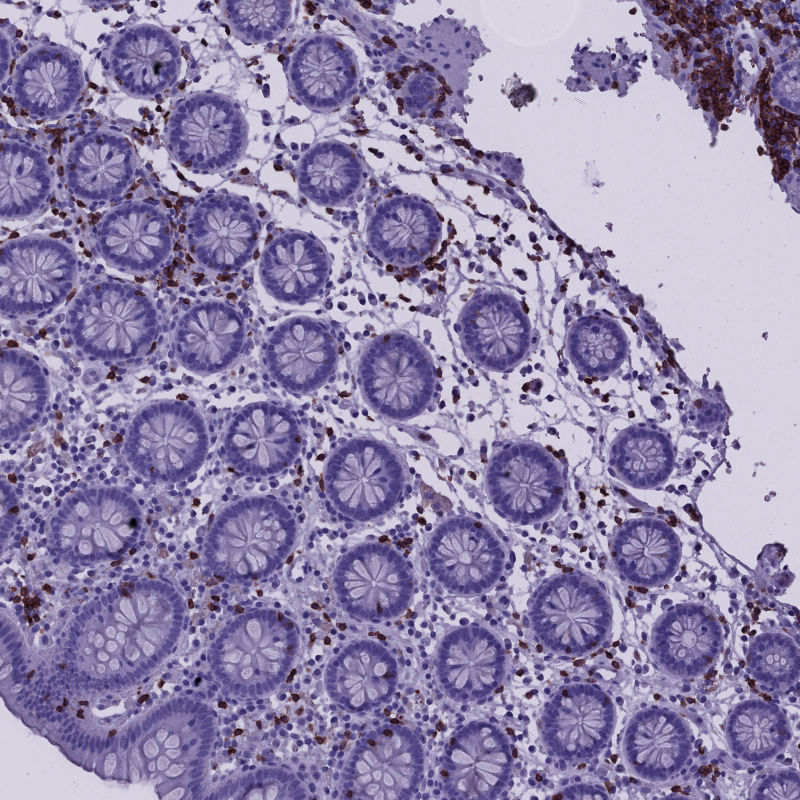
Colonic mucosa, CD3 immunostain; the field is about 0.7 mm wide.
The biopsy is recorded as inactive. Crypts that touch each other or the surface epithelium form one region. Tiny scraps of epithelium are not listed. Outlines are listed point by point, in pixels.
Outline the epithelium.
(44, 48) (22, 62) (15, 76) (14, 92) (25, 111) (43, 119) (54, 119) (69, 111) (83, 87) (82, 68) (68, 52)
(151, 25) (140, 25) (126, 31) (119, 37) (110, 55) (114, 80) (123, 91) (134, 97) (148, 97) (162, 91) (177, 77) (180, 69) (179, 50) (173, 37)
(198, 94) (176, 107) (168, 126) (168, 148) (185, 168) (209, 173) (240, 158) (247, 144) (247, 125) (240, 110) (218, 94)
(224, 2) (224, 14) (234, 31) (254, 42) (267, 41) (277, 36) (286, 27) (291, 16) (291, 0)
(323, 32) (306, 41) (296, 52) (290, 80) (294, 92) (306, 105) (327, 112) (350, 98) (358, 79) (358, 65) (348, 46)
(421, 73) (407, 84) (402, 93) (402, 103) (410, 112) (423, 111) (437, 94) (437, 87) (434, 81)
(794, 60) (776, 71) (771, 79) (770, 89) (780, 106) (799, 113) (799, 60)
(74, 253) (61, 242) (42, 236) (2, 247) (0, 312) (31, 315) (61, 303) (76, 278)
(0, 142) (0, 218) (23, 219) (37, 211) (48, 195) (48, 167) (43, 156) (29, 147)
(122, 137) (98, 133) (74, 145) (68, 158) (67, 180) (78, 196) (86, 200) (107, 200) (128, 185) (135, 155) (130, 143)
(136, 203) (105, 218) (97, 233) (97, 244) (102, 258) (111, 266) (142, 273) (154, 270) (164, 261) (171, 247) (171, 231) (164, 214) (151, 205)
(221, 195) (204, 202) (194, 212) (189, 246) (199, 263) (210, 270) (229, 273) (249, 260) (258, 242) (259, 227) (243, 200)
(291, 231) (269, 244) (263, 253) (259, 274) (270, 295) (283, 302) (299, 304) (323, 291) (330, 274) (331, 260) (323, 242) (304, 232)
(321, 142) (303, 157) (298, 169) (298, 184) (314, 202) (321, 205) (340, 205) (360, 187) (362, 163) (358, 155) (339, 141)
(418, 198) (403, 196) (388, 200) (377, 208) (368, 222) (368, 241) (389, 266) (417, 262) (430, 254) (439, 241) (439, 217) (433, 208)
(0, 349) (0, 441) (9, 441) (38, 423) (49, 387) (42, 368) (29, 354)
(85, 288) (68, 313) (72, 335) (84, 352) (101, 360) (128, 360) (151, 344) (157, 333) (157, 314) (142, 291) (116, 282)
(219, 301) (195, 306) (178, 324) (175, 334) (177, 357) (186, 368) (197, 374) (211, 375) (227, 369) (243, 348) (245, 327) (234, 309)
(295, 317) (281, 324) (272, 334) (265, 349) (265, 360) (278, 383) (291, 391) (307, 393) (326, 383) (334, 374) (337, 347) (325, 320)
(393, 331) (366, 345) (357, 371) (370, 407) (384, 417) (404, 420) (426, 408) (438, 380) (425, 348) (411, 336)
(495, 291) (470, 301) (460, 313) (458, 328) (468, 355) (487, 369) (501, 371) (515, 366) (526, 354) (531, 324) (513, 296)
(594, 314) (584, 317) (571, 328) (567, 352) (577, 368) (589, 376) (598, 377) (617, 369) (625, 359) (629, 345) (618, 323)
(0, 479) (0, 558) (20, 513) (19, 501) (15, 492) (6, 482)
(135, 500) (116, 487) (89, 487) (71, 495) (50, 521) (49, 553) (66, 564) (119, 558) (136, 541) (142, 526)
(161, 400) (136, 415) (128, 431) (125, 453) (134, 469) (158, 482) (176, 482) (201, 466) (208, 449) (208, 435) (197, 411) (179, 401)
(282, 504) (268, 496) (252, 496) (216, 517) (203, 552) (205, 565) (216, 578) (255, 581) (283, 563) (295, 545) (297, 525)
(264, 401) (248, 404) (237, 412) (224, 439) (228, 463) (253, 476) (285, 469) (299, 453) (303, 440) (289, 412)
(357, 438) (330, 458) (324, 474) (326, 491) (341, 512) (370, 521) (397, 504) (404, 487) (404, 469) (397, 454) (384, 443)
(520, 442) (504, 448) (492, 458) (485, 483) (489, 497) (501, 514) (517, 523) (530, 523) (552, 514) (559, 507) (564, 482) (560, 469) (544, 449) (531, 442)
(627, 428) (616, 438) (610, 450) (610, 460) (620, 477) (634, 488) (651, 489) (662, 484) (674, 465) (672, 443) (659, 431) (642, 427)
(695, 401) (689, 409) (691, 421) (698, 427) (715, 429) (726, 419) (726, 408) (717, 401) (706, 398)
(0, 612) (0, 697) (78, 767) (124, 786) (148, 784) (157, 799) (308, 799) (299, 779) (279, 767) (215, 784) (215, 716) (195, 698) (172, 698) (122, 727) (86, 709) (89, 699) (137, 686) (173, 652) (186, 606) (171, 584) (121, 584) (87, 603) (48, 646) (25, 640)
(276, 611) (246, 612) (229, 621) (210, 644) (210, 668) (234, 696) (269, 695) (290, 672) (299, 651) (299, 636) (295, 624)
(363, 543) (346, 554) (334, 571) (338, 600) (355, 618) (377, 621) (395, 617) (411, 600) (413, 576) (404, 559) (389, 546)
(447, 519) (431, 535) (425, 549) (431, 572) (443, 586) (462, 596) (488, 590) (504, 567) (499, 542) (478, 521) (468, 517)
(456, 628) (445, 633) (437, 642) (433, 659) (435, 674) (442, 688) (455, 700) (484, 699) (504, 678) (506, 652) (496, 636) (483, 627)
(564, 573) (537, 591) (529, 615) (539, 645) (556, 653) (579, 656) (597, 648) (607, 637) (613, 610) (605, 593) (584, 573)
(633, 519) (616, 534) (613, 540) (611, 556) (614, 567) (618, 573) (636, 585) (643, 587) (658, 585) (673, 575) (679, 563) (680, 540) (661, 521) (650, 518)
(682, 604) (655, 625) (650, 652) (668, 674) (692, 677) (707, 671) (723, 650) (723, 631) (714, 613) (705, 606)
(764, 633) (749, 644) (746, 652) (748, 667) (760, 682) (773, 688) (788, 687) (799, 678) (799, 650) (783, 634)
(370, 640) (356, 640) (329, 663) (324, 676) (330, 697) (353, 713) (366, 712) (386, 703) (398, 680) (398, 667) (393, 657)
(418, 734) (393, 723) (362, 737) (341, 772) (339, 799) (412, 799) (425, 768)
(497, 727) (486, 721) (473, 721) (449, 739) (440, 768) (443, 790) (449, 799) (496, 799) (506, 788) (514, 756)
(592, 685) (562, 688) (545, 705) (538, 729) (543, 743) (565, 760) (582, 761) (596, 755) (614, 730) (614, 705) (606, 693)
(652, 707) (632, 718) (623, 749) (637, 774) (650, 780) (663, 780) (685, 765) (691, 751) (690, 730) (671, 710)
(752, 699) (740, 703) (730, 713) (725, 736) (734, 754) (745, 761) (758, 763) (773, 758) (786, 748) (791, 728) (777, 705)
(610, 799) (605, 791) (586, 783) (565, 788) (549, 799)
(799, 774) (792, 770) (780, 770) (770, 774) (757, 785) (752, 799) (799, 799)
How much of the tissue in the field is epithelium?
About 40%.